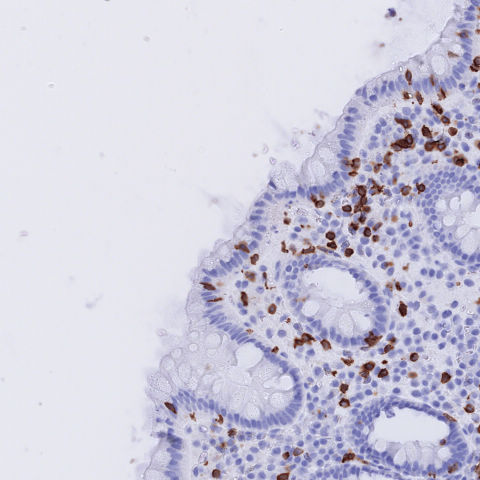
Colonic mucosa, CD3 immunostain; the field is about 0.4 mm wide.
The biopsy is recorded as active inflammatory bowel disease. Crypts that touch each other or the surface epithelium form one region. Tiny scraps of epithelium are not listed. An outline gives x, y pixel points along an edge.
Epithelium:
(479, 0) (456, 2) (426, 51) (358, 87) (299, 169) (284, 163) (270, 172) (232, 237) (199, 262) (183, 308) (182, 334) (160, 333) (167, 350) (160, 367) (146, 379) (150, 404) (144, 425) (157, 443) (148, 452) (141, 479) (186, 479) (188, 444) (183, 431) (188, 421) (210, 418) (263, 432) (288, 427) (298, 418) (305, 403) (300, 371) (237, 318) (227, 301) (227, 287) (258, 261) (285, 210) (303, 203) (324, 204) (348, 187) (359, 170) (366, 126) (382, 109) (401, 102) (444, 101) (464, 88) (478, 65); excluding (251, 345) (261, 353) (262, 357) (254, 366) (244, 369) (244, 371) (249, 375) (251, 379) (247, 383) (244, 382) (246, 378) (239, 369) (237, 369) (234, 373) (238, 376) (231, 378) (229, 376) (229, 370) (238, 363) (238, 351) (242, 347)
(275, 261) (274, 281) (290, 313) (320, 341) (341, 349) (368, 349) (383, 339) (390, 308) (381, 286) (365, 269) (312, 247); excluding (305, 279) (310, 273) (321, 268) (333, 268) (347, 273) (354, 280) (358, 293) (362, 297) (359, 300) (345, 300) (329, 295) (323, 296) (321, 294) (323, 290) (316, 283) (308, 283)
(418, 174) (414, 191) (428, 236) (453, 259) (479, 265) (479, 227) (464, 219) (479, 204) (479, 177) (449, 164)
(470, 445) (450, 414) (384, 396) (354, 410) (348, 422) (354, 448) (383, 468) (346, 463) (295, 479) (439, 478) (463, 469); excluding (372, 437) (376, 422) (382, 416) (387, 419) (394, 418) (396, 410) (407, 409) (417, 415) (422, 414) (435, 419) (446, 426) (446, 434) (435, 441) (415, 440) (401, 443) (389, 440) (382, 445) (377, 437)
Epithelium makes up about 50% of the tissue, in 4 regions, 3 cut by the border.